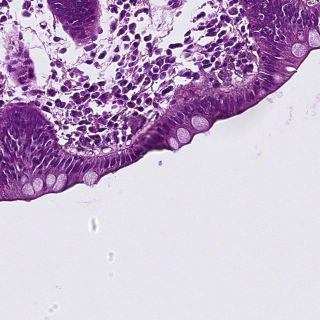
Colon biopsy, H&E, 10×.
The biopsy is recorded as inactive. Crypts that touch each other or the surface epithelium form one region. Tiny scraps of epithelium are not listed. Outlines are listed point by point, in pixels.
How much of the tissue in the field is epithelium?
About 40%.
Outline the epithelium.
319,3 241,0 259,55 255,75 227,90 196,85 179,90 163,115 122,150 93,157 76,155 60,143 52,124 39,110 27,104 12,105 0,118 0,202 29,202 78,184 96,184 149,152 175,153 196,135 208,133 216,122 256,106 279,90 310,53 319,49
47,0 50,10 74,41 83,44 95,38 101,17 98,0